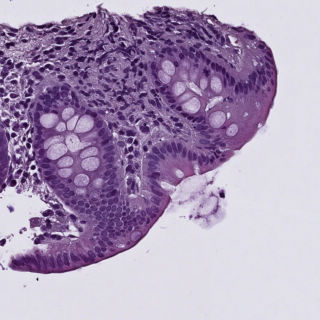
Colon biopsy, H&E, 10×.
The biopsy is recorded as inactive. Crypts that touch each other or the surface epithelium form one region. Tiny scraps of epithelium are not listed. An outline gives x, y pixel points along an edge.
Epithelium:
0,118 0,191 10,168 9,144
255,31 238,30 239,69 188,44 166,45 150,57 155,89 194,133 157,144 134,189 126,186 101,116 65,83 40,92 32,108 39,170 81,223 75,236 16,257 16,271 62,274 127,251 164,214 179,185 226,163 266,122 278,92 279,71
Epithelium makes up about 50% of the tissue, in 2 regions, 1 cut by the border.